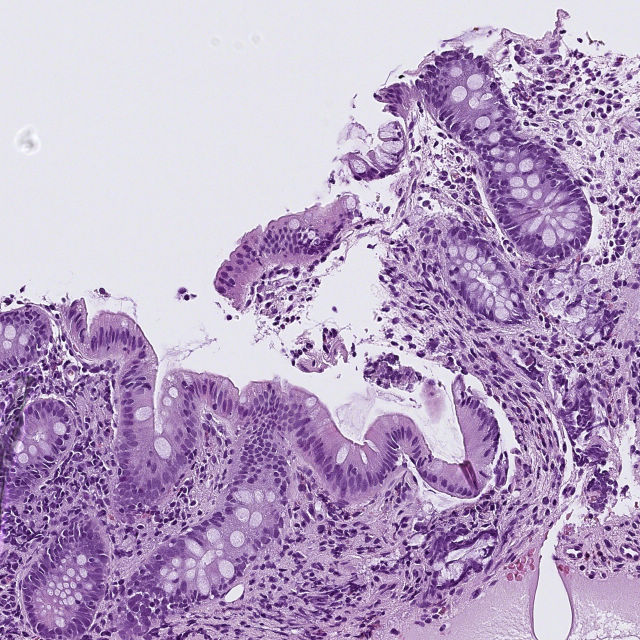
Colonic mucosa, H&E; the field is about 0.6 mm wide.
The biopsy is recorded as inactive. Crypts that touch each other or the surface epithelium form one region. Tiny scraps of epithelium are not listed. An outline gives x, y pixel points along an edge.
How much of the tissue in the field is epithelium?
About 40%.
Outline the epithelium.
373,95 395,119 378,128 381,144 341,158 355,177 373,181 398,171 409,146 398,119 406,120 414,105 424,106 479,158 488,203 521,252 558,267 587,245 593,215 579,180 557,150 520,133 485,58 464,47 446,51 416,79
358,196 343,191 332,204 284,216 246,233 215,278 217,293 237,305 266,267 302,265 324,255 360,212
420,224 415,238 444,258 449,286 469,311 503,328 528,318 510,268 486,241 450,216 432,216
38,307 25,306 0,313 0,379 36,361 54,333 51,321
64,312 83,353 122,362 113,498 121,519 132,521 171,492 201,441 204,411 226,420 235,435 226,487 212,513 156,550 129,583 118,614 123,637 219,599 244,577 284,521 292,488 288,444 336,497 356,504 383,490 409,464 430,486 458,498 478,494 493,474 497,489 506,482 509,460 500,446 499,423 459,376 451,391 465,459 451,463 433,455 422,431 405,415 379,417 364,441 355,443 314,394 278,381 240,389 219,375 174,370 155,398 157,356 127,314 102,311 89,319 80,302
356,346 352,344 347,349 339,334 339,330 325,326 321,330 322,343 320,349 316,350 314,348 315,342 304,335 295,340 295,348 286,349 283,355 290,361 293,367 296,367 301,372 320,374 328,367 335,366 339,357 342,358 344,363 347,363 356,351
362,373 365,379 373,381 384,389 389,389 391,386 404,386 409,391 415,383 423,383 425,390 431,392 435,386 434,381 425,379 419,372 410,367 397,368 396,365 399,362 399,357 394,353 384,354 374,361 367,360 366,367
558,367 549,374 549,392 566,429 572,468 582,481 587,503 599,510 605,506 613,485 610,446 593,408 589,382 576,371
55,399 36,401 18,414 2,435 1,502 12,504 29,496 50,475 67,450 75,425 71,412
86,514 62,530 22,584 29,622 46,639 76,639 87,631 106,590 109,548
495,530 471,531 464,524 430,530 424,538 424,552 434,567 432,585 446,591 476,568 485,568 497,545